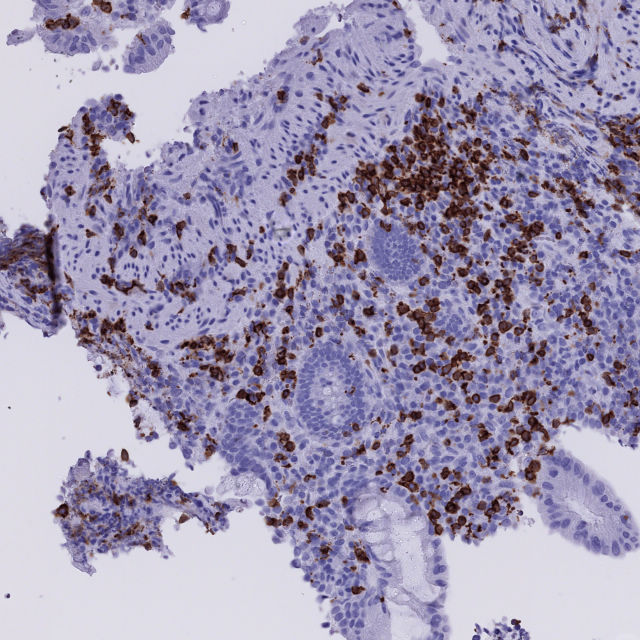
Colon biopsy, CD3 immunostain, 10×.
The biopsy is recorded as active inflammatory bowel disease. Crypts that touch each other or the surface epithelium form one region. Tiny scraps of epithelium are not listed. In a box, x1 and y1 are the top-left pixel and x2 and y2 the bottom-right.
Epithelium makes up about 10% of the tissue, in 8 regions, 4 cut by the border.
Epithelium:
x1=34 y1=0 x2=105 y2=57
x1=123 y1=21 x2=175 y2=75
x1=183 y1=0 x2=230 y2=26
x1=368 y1=220 x2=426 y2=285
x1=296 y1=344 x2=369 y2=443
x1=219 y1=402 x2=276 y2=508
x1=332 y1=475 x2=450 y2=639
x1=532 y1=450 x2=639 y2=557